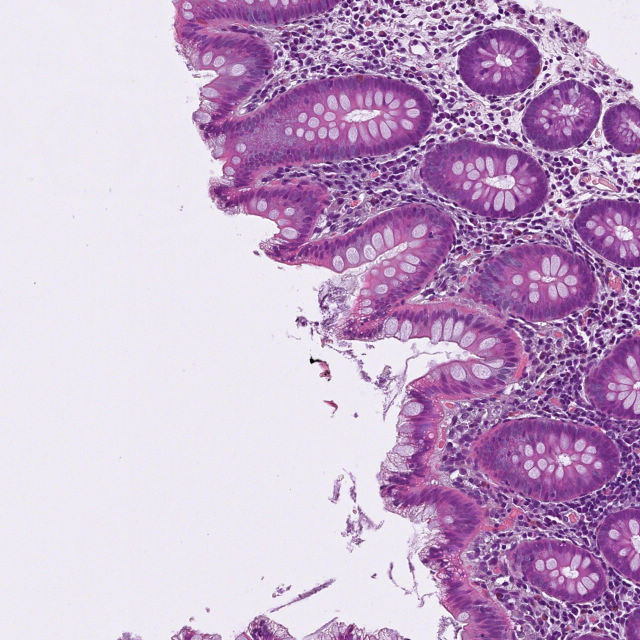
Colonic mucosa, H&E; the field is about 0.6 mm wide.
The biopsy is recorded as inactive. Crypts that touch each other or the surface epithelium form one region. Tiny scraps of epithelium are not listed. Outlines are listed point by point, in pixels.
Epithelium:
179,0 177,40 194,67 215,74 192,118 222,162 222,175 210,189 219,208 274,222 278,231 265,252 275,261 338,274 365,268 342,326 348,339 427,338 455,343 469,355 432,365 407,387 398,416 399,440 378,476 380,493 394,511 425,522 431,532 421,560 438,579 445,608 462,626 461,639 509,639 512,626 506,614 473,586 464,569 463,554 482,516 471,501 441,484 441,426 448,403 504,390 522,363 515,334 475,306 532,322 559,319 593,300 598,289 582,258 564,249 526,244 489,259 470,279 463,302 408,304 454,240 453,222 443,212 407,204 345,235 310,242 326,202 321,188 254,187 256,179 278,166 377,157 411,146 431,125 430,101 403,81 354,75 308,82 251,114 234,117 270,73 273,55 258,38 214,29 226,23 279,26 322,14 344,0
461,51 459,74 467,86 483,96 506,97 526,90 542,65 537,47 511,29 490,29
522,119 529,139 549,151 582,145 600,121 614,148 628,155 639,154 639,106 625,102 603,114 598,94 577,80 548,88 529,104
421,170 436,192 489,220 513,220 534,212 550,188 529,154 470,139 439,145
584,208 575,221 584,243 619,266 639,267 639,203 600,199
633,337 601,362 587,380 586,392 602,411 622,420 639,421 639,337
475,450 479,467 492,479 547,502 598,489 620,464 615,446 600,432 539,418 501,426
625,509 604,521 598,531 598,544 618,572 639,582 639,509
235,639 295,639 288,632 280,633 273,625 266,622 261,622 255,628 242,633
320,638 320,639 402,639 397,634 389,633 386,635 380,632 376,634 365,633 357,628 350,626 345,629 333,630
512,554 512,562 533,585 562,601 586,603 606,588 605,574 594,557 569,542 538,539
Epithelium makes up about 55% of the tissue, in 11 regions, 7 cut by the border.